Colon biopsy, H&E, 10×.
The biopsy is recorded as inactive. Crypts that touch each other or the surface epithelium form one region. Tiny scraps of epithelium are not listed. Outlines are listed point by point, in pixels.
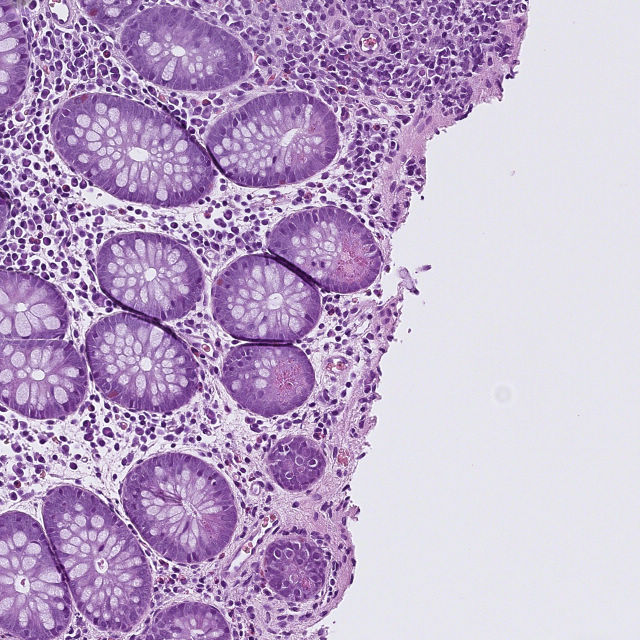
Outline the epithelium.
11,0 0,0 0,112 22,95 31,63 27,35
341,144 335,115 299,91 268,93 230,111 203,145 175,113 104,93 69,100 51,123 55,148 75,170 122,201 157,210 192,205 219,176 254,189 303,182 328,167
77,0 103,27 128,22 120,38 121,50 136,72 157,86 187,93 216,91 239,81 251,68 251,58 237,38 182,8 156,6 133,18 142,0
193,253 154,232 106,242 96,275 122,311 86,334 85,358 67,338 69,308 58,287 31,272 0,270 0,401 36,421 63,418 83,401 91,375 106,398 128,409 164,414 187,404 199,368 165,323 201,298 206,282
341,208 314,207 285,218 265,252 237,259 216,281 213,315 240,342 224,360 222,383 257,415 287,414 312,393 316,374 298,343 321,317 321,293 356,293 381,272 384,257 372,233
0,515 1,628 24,639 54,639 69,625 74,606 104,631 127,633 142,619 152,599 151,565 125,523 92,492 71,484 51,491 42,523 16,510
156,455 128,475 123,506 129,520 155,551 171,561 196,564 219,554 239,520 227,480 196,456 178,451
289,436 281,440 271,451 267,459 267,470 272,479 282,488 299,493 309,489 320,479 327,461 313,441 303,436
140,639 232,639 230,626 217,608 200,601 185,601 162,612
278,539 265,553 264,570 267,581 277,594 289,602 302,603 310,600 321,590 327,578 324,557 314,545 301,537
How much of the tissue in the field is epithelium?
About 45%.